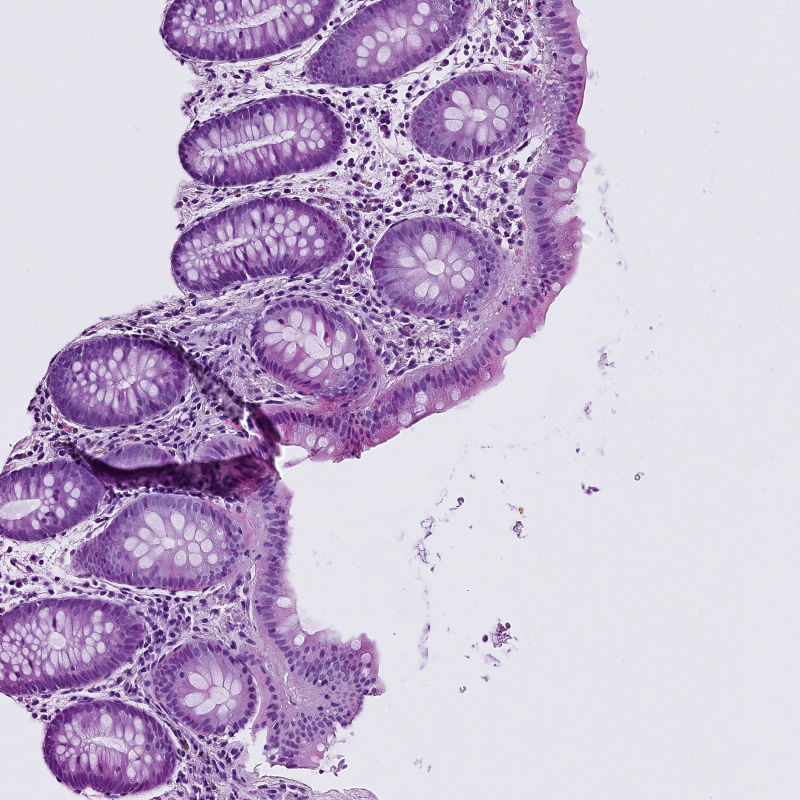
Colonic mucosa, H&E; the field is about 0.7 mm wide.
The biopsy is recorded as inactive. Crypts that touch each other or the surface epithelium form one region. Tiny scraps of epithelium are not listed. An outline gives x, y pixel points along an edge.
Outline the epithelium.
(573, 0) (535, 0) (539, 29) (553, 62) (543, 81) (499, 70) (469, 71) (434, 90) (412, 116) (410, 132) (416, 145) (433, 157) (458, 163) (500, 153) (537, 123) (544, 127) (542, 154) (523, 197) (528, 227) (524, 277) (476, 342) (449, 361) (412, 372) (372, 400) (370, 387) (381, 370) (353, 320) (314, 299) (280, 300) (253, 323) (250, 347) (265, 371) (314, 395) (317, 408) (259, 410) (253, 415) (253, 435) (215, 438) (189, 463) (141, 443) (89, 464) (57, 459) (0, 476) (0, 536) (28, 544) (85, 521) (106, 485) (235, 490) (247, 480) (265, 478) (248, 495) (249, 510) (240, 517) (187, 497) (145, 496) (84, 543) (71, 564) (90, 578) (187, 593) (222, 584) (255, 563) (252, 610) (266, 653) (235, 652) (214, 639) (193, 640) (158, 663) (152, 687) (173, 716) (198, 734) (231, 737) (249, 723) (254, 734) (265, 730) (262, 754) (270, 767) (318, 768) (337, 728) (350, 725) (365, 697) (376, 696) (380, 689) (379, 657) (369, 640) (343, 641) (326, 630) (310, 633) (300, 623) (288, 579) (293, 497) (275, 458) (281, 446) (296, 446) (311, 460) (340, 461) (386, 442) (491, 386) (504, 370) (505, 357) (544, 323) (550, 305) (572, 279) (581, 250) (579, 219) (560, 219) (573, 203) (589, 158) (578, 123) (588, 53)
(161, 34) (169, 48) (186, 57) (249, 62) (311, 39) (339, 0) (176, 0)
(346, 134) (339, 117) (315, 98) (281, 95) (195, 126) (182, 138) (178, 156) (196, 181) (245, 186) (326, 167) (341, 153)
(476, 0) (374, 3) (328, 38) (310, 58) (306, 74) (315, 84) (343, 88) (393, 81) (434, 59) (463, 35)
(347, 236) (332, 216) (297, 198) (251, 199) (184, 233) (173, 248) (172, 275) (186, 290) (207, 295) (233, 284) (312, 274) (340, 260)
(383, 236) (371, 263) (374, 281) (394, 306) (445, 320) (480, 312) (503, 284) (498, 247) (458, 222) (420, 217)
(48, 371) (49, 392) (59, 411) (92, 429) (125, 427) (169, 410) (188, 380) (180, 350) (137, 335) (82, 341) (65, 350)
(142, 621) (122, 605) (98, 598) (40, 598) (0, 616) (0, 692) (31, 697) (105, 679) (142, 645)
(46, 728) (45, 762) (60, 782) (78, 790) (143, 794) (167, 783) (177, 765) (178, 752) (167, 729) (144, 710) (117, 700) (75, 704)
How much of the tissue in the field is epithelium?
About 60%.